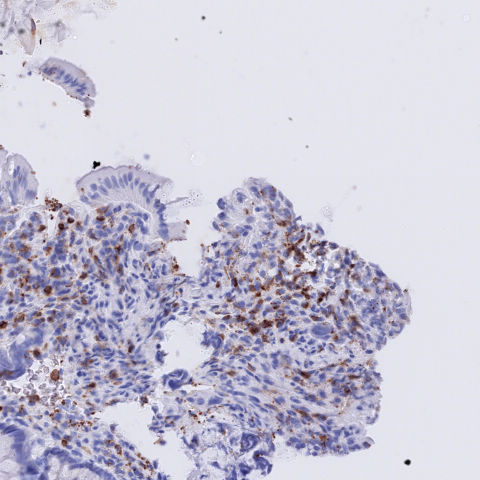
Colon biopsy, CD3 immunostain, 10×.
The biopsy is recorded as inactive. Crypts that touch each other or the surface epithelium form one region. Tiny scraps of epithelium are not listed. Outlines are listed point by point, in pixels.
Epithelium:
39,66 44,77 64,88 69,95 89,108 93,105 95,86 88,74 68,60 49,57
0,144 0,212 34,204 39,185 35,170 21,154 10,154
76,181 79,199 85,205 97,207 111,200 135,201 154,215 157,233 165,241 184,239 188,223 167,220 174,203 163,197 165,187 171,183 168,178 138,165 104,166
41,317 8,346 0,347 0,381 18,380 34,364 47,337 47,325
0,420 0,479 120,479 58,447 36,453 24,429
Epithelium makes up about 10% of the tissue, in 5 regions, 3 cut by the border.